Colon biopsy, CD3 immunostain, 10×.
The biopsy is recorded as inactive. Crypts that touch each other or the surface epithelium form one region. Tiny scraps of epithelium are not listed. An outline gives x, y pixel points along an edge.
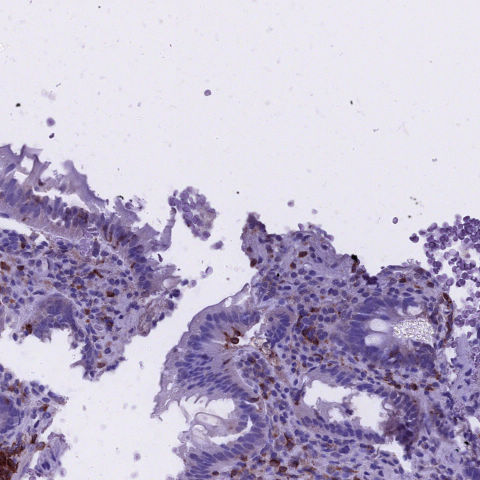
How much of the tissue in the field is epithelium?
About 35%.
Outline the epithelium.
(0, 147) (1, 217) (71, 239) (99, 237) (125, 259) (143, 297) (162, 300) (179, 293) (183, 279) (176, 274) (176, 265) (165, 264) (162, 256) (172, 245) (176, 209) (170, 210) (161, 231) (148, 223) (140, 227) (139, 211) (130, 200) (118, 195) (110, 211) (109, 200) (97, 195) (72, 162) (64, 164) (66, 175) (42, 180) (48, 165) (39, 160) (36, 149) (24, 146) (17, 155) (8, 145); excluding (34, 192) (35, 191) (45, 192) (54, 188) (65, 194) (75, 193) (81, 198) (89, 209) (85, 210) (77, 206) (73, 206) (69, 208) (67, 204) (60, 197) (57, 197) (54, 200) (52, 200) (47, 196) (41, 197) (38, 195) (35, 195)
(42, 299) (28, 320) (30, 332) (41, 342) (49, 342) (56, 330) (66, 330) (71, 339) (70, 348) (78, 349) (81, 355) (74, 365) (83, 369) (84, 378) (93, 378) (98, 367) (97, 352) (79, 324) (74, 306) (60, 295)
(291, 308) (278, 303) (261, 307) (244, 286) (200, 311) (163, 364) (150, 415) (158, 419) (175, 403) (188, 426) (171, 448) (183, 469) (168, 479) (221, 479) (227, 467) (247, 459) (264, 443) (264, 403) (241, 380) (234, 348) (256, 325) (258, 339) (272, 347) (280, 345) (296, 325)
(290, 390) (296, 417) (314, 431) (375, 444) (395, 440) (406, 445) (428, 427) (428, 416) (416, 397) (385, 384) (362, 381) (339, 365) (324, 364) (299, 375); excluding (354, 398) (364, 394) (380, 401) (382, 417) (375, 428) (365, 426) (361, 423) (361, 419) (353, 403); excluding (305, 401) (307, 391) (312, 388) (315, 382) (318, 382) (331, 388) (342, 388) (349, 391) (339, 401) (326, 400) (320, 397) (314, 403) (311, 404)
(329, 334) (337, 346) (381, 368) (427, 369) (434, 363) (442, 324) (438, 309) (425, 299) (372, 296)
(0, 391) (0, 435) (18, 425) (19, 411) (15, 404)